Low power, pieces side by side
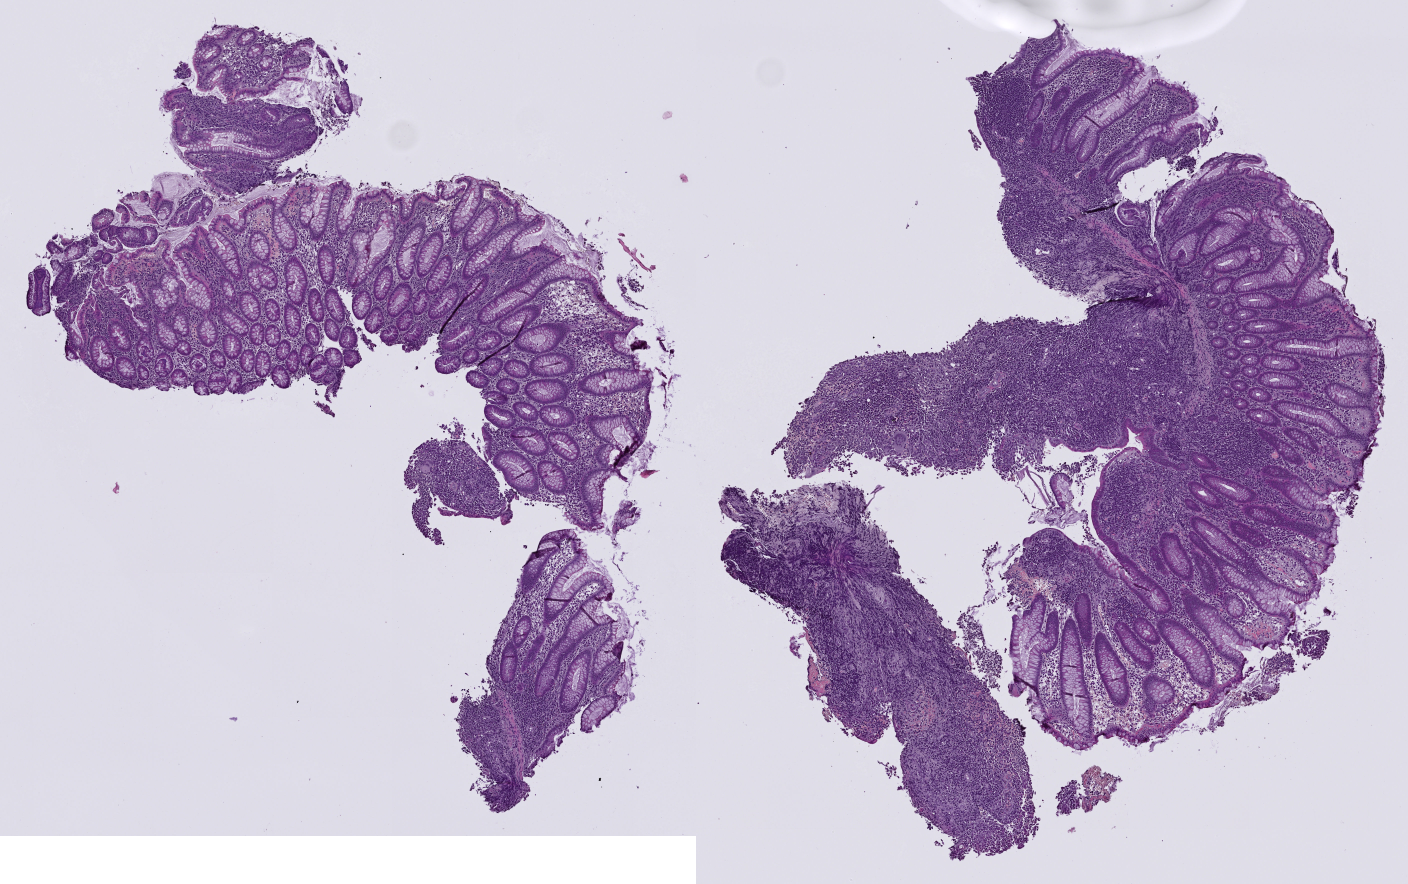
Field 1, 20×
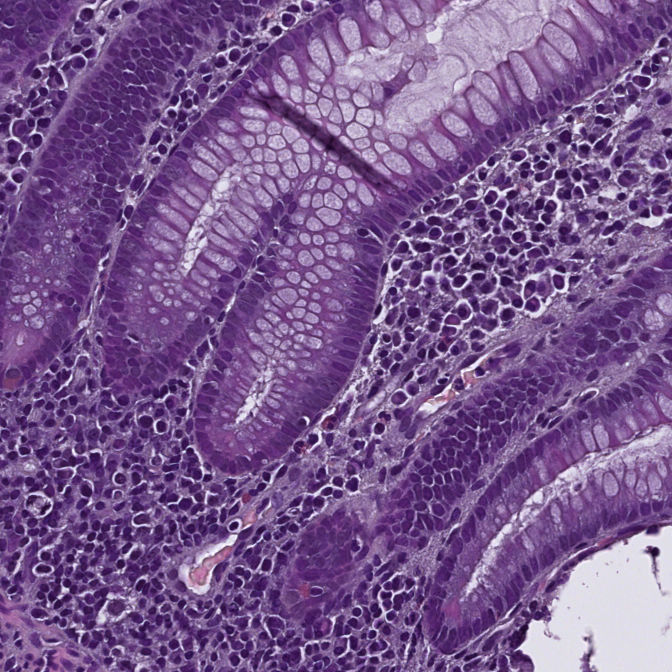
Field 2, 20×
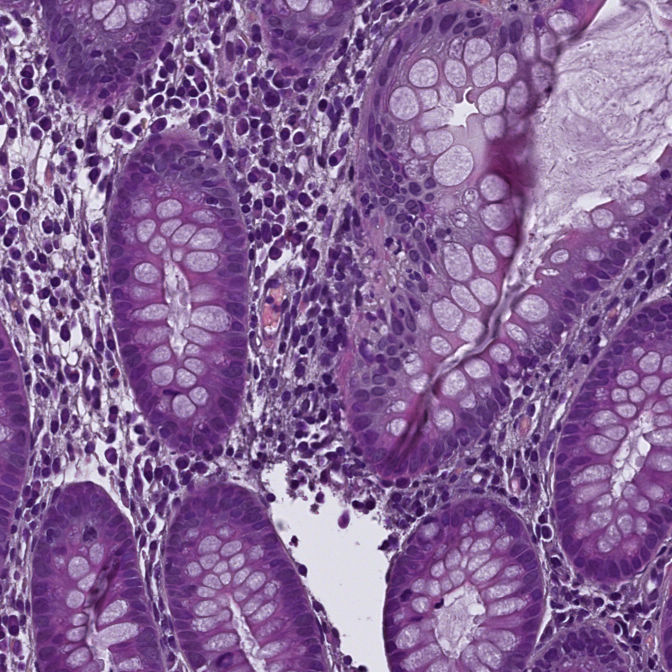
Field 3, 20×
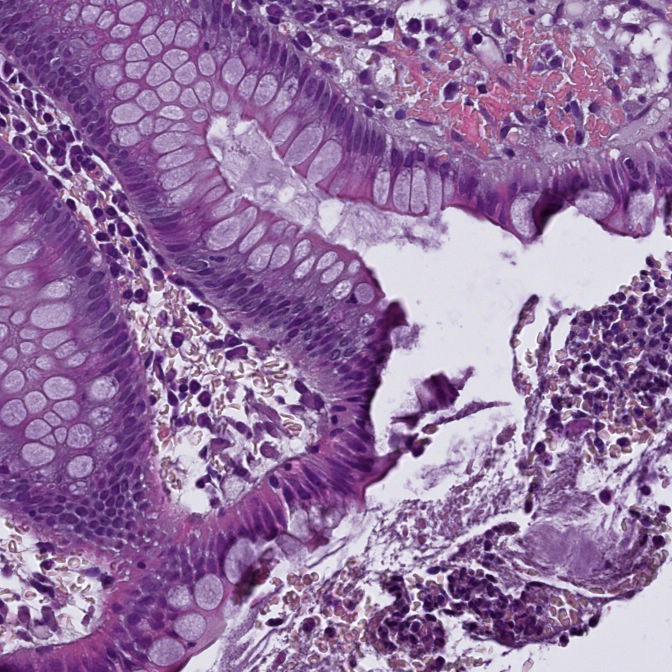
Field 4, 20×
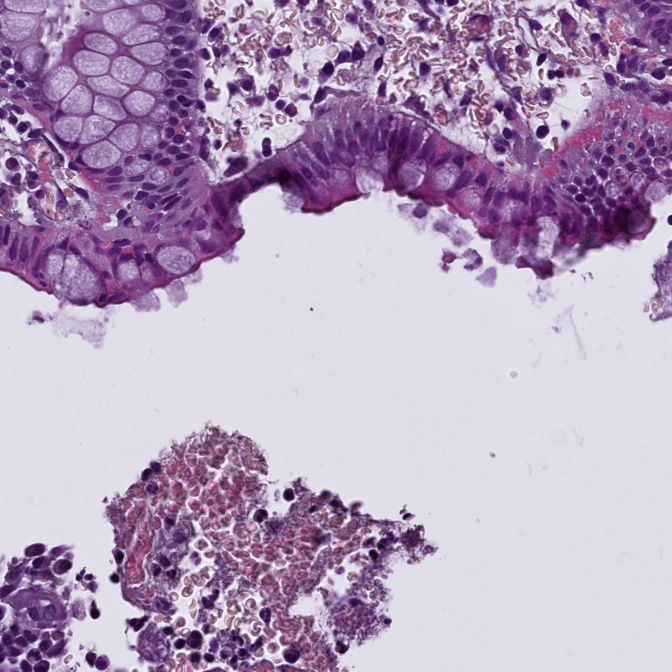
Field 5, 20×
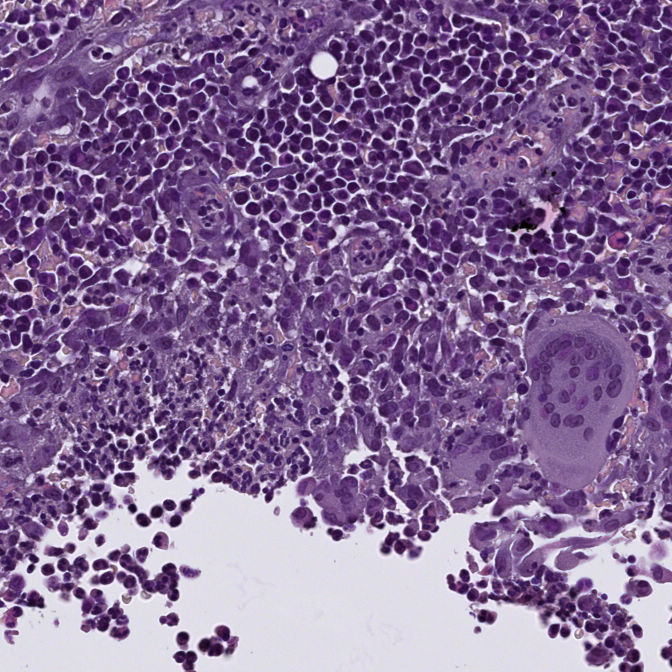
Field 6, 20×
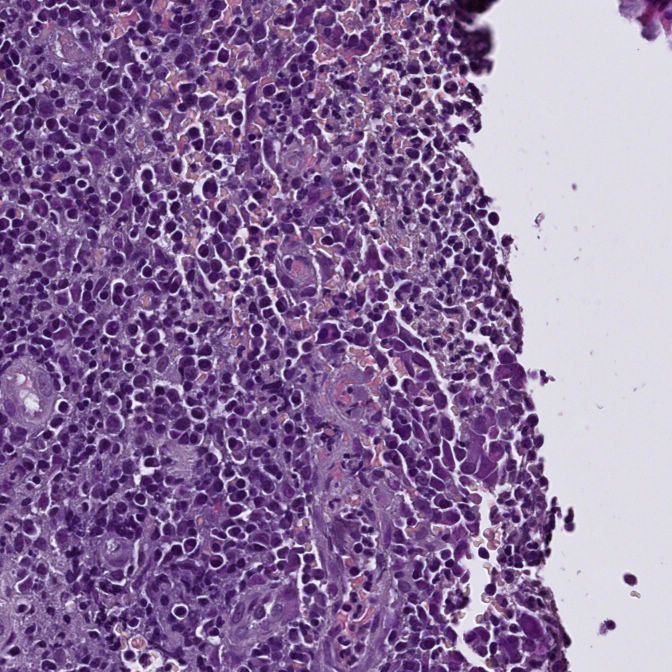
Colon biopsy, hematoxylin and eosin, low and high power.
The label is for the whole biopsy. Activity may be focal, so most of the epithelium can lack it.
Active colitis: neutrophils are present within the epithelium.